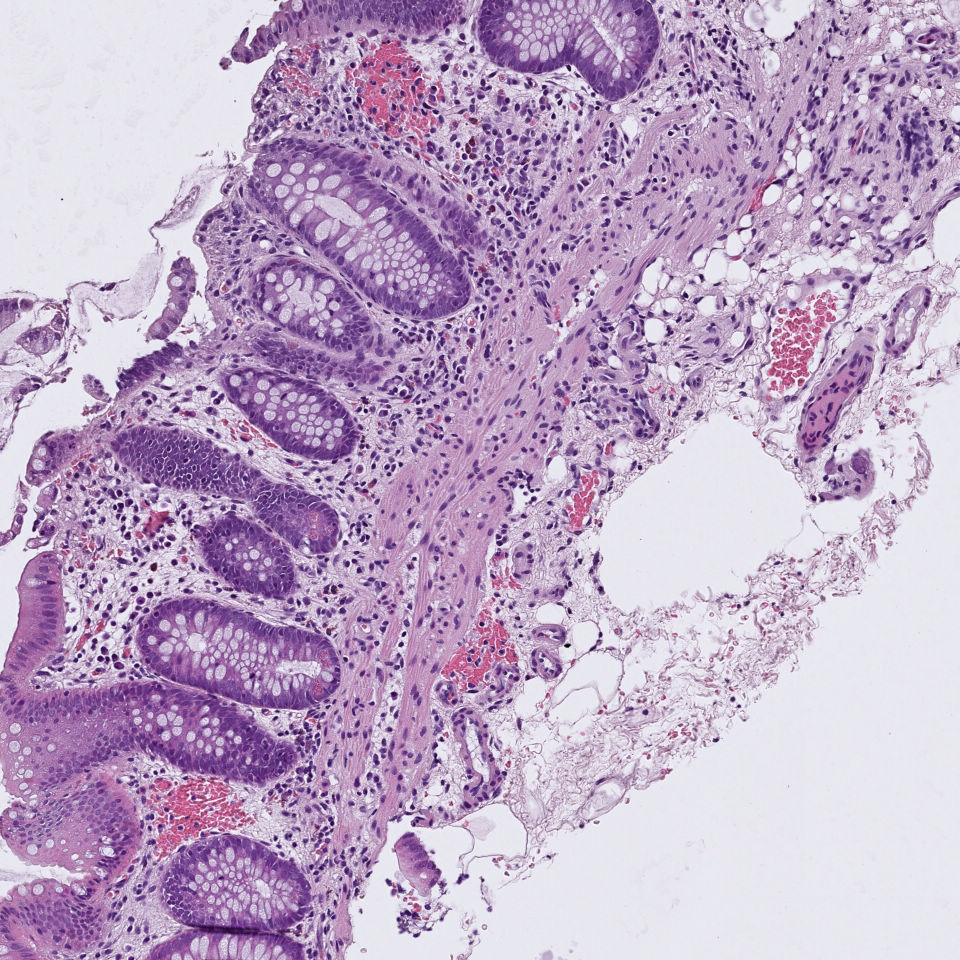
Colonic mucosa, H&E; the field is about 0.9 mm wide.
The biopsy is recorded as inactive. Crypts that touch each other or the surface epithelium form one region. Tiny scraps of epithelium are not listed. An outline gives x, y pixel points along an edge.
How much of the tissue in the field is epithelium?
About 25%.
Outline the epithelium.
(231, 56) (249, 64) (282, 42) (291, 47) (343, 31) (383, 29) (424, 36) (465, 24) (468, 8) (464, 0) (289, 0) (250, 41) (245, 31)
(478, 40) (495, 64) (536, 75) (575, 67) (614, 102) (637, 89) (661, 44) (646, 0) (484, 0)
(259, 149) (245, 186) (249, 205) (304, 241) (368, 298) (425, 321) (469, 303) (473, 288) (461, 263) (379, 183) (381, 178) (425, 207) (456, 244) (475, 251) (488, 247) (491, 238) (478, 218) (426, 173) (296, 135) (279, 135)
(29, 300) (25, 298) (0, 299) (0, 334) (8, 327) (14, 325) (21, 318) (23, 312) (26, 313) (32, 310) (33, 306)
(42, 380) (35, 375) (26, 375) (24, 378) (14, 385) (10, 393) (13, 402) (16, 402) (18, 399) (22, 398) (28, 392) (36, 390) (42, 385)
(69, 312) (59, 310) (47, 325) (30, 326) (20, 334) (16, 343) (29, 354) (41, 358) (59, 346) (70, 327)
(87, 374) (82, 381) (85, 391) (95, 400) (106, 404) (110, 404) (113, 401) (113, 399) (110, 394) (105, 390) (100, 380) (92, 374)
(185, 257) (176, 260) (171, 267) (166, 281) (169, 289) (168, 300) (160, 316) (149, 327) (146, 335) (148, 341) (159, 340) (166, 341) (167, 343) (161, 348) (138, 358) (130, 368) (121, 373) (116, 383) (117, 395) (121, 399) (124, 399) (156, 377) (171, 375) (192, 368) (193, 358) (190, 349) (177, 342) (166, 341) (180, 326) (188, 311) (190, 300) (197, 288) (196, 273) (189, 260)
(276, 256) (252, 275) (251, 302) (281, 330) (337, 355) (257, 330) (239, 349) (275, 371) (227, 368) (220, 385) (248, 420) (281, 448) (311, 460) (334, 461) (351, 454) (359, 440) (352, 416) (331, 394) (281, 371) (371, 387) (387, 375) (399, 347) (340, 280) (300, 259)
(23, 503) (19, 503) (16, 506) (11, 528) (5, 533) (0, 532) (0, 546) (12, 540) (20, 532) (23, 522) (23, 515) (27, 511) (27, 508)
(81, 431) (65, 430) (47, 434) (35, 445) (26, 465) (26, 480) (29, 484) (27, 486) (19, 480) (16, 489) (19, 495) (26, 499) (29, 495) (30, 486) (42, 487) (36, 502) (42, 509) (33, 509) (36, 514) (32, 525) (33, 531) (47, 514) (58, 512) (52, 507) (56, 503) (57, 496) (55, 477) (70, 463) (84, 445) (84, 434)
(110, 442) (119, 461) (148, 484) (183, 494) (245, 501) (301, 555) (324, 555) (338, 544) (340, 521) (330, 505) (302, 488) (274, 481) (238, 454) (192, 430) (138, 426)
(55, 550) (40, 552) (20, 578) (17, 628) (0, 674) (0, 759) (16, 798) (0, 818) (0, 834) (24, 861) (83, 876) (38, 878) (2, 898) (0, 959) (44, 959) (42, 947) (87, 952) (105, 938) (108, 888) (143, 836) (135, 807) (116, 781) (128, 760) (160, 758) (186, 773) (257, 788) (279, 780) (298, 760) (290, 743) (255, 719) (168, 684) (34, 690) (30, 676) (56, 650) (66, 625) (63, 564)
(136, 636) (142, 660) (156, 673) (249, 706) (311, 708) (343, 679) (338, 654) (323, 635) (271, 625) (201, 597) (160, 605)
(194, 533) (203, 561) (225, 582) (269, 600) (296, 591) (299, 580) (287, 548) (255, 523) (229, 514)
(167, 866) (158, 901) (188, 929) (145, 959) (306, 959) (288, 933) (313, 898) (296, 864) (253, 839) (222, 835) (183, 849)
(407, 832) (395, 845) (399, 867) (409, 883) (428, 896) (433, 887) (444, 886) (442, 873) (418, 837)